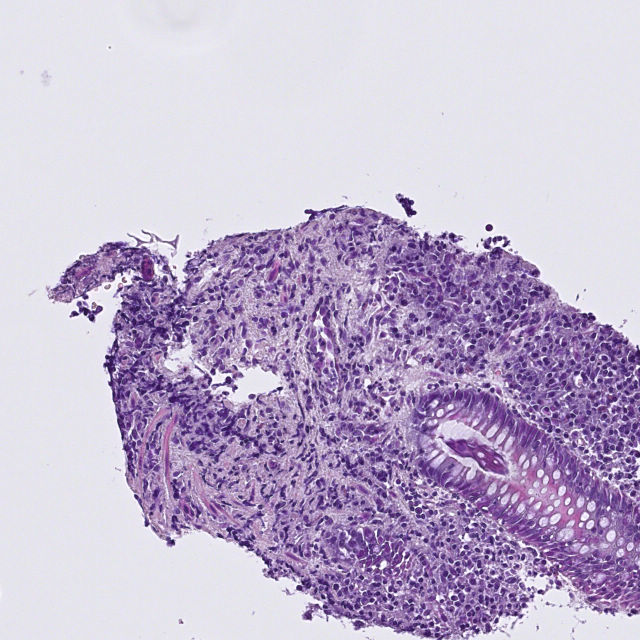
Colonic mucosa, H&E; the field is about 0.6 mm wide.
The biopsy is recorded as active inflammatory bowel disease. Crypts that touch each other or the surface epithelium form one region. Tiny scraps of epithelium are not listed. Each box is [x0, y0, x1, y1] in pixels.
Epithelium makes up about 15% of the tissue, in 1 region, 1 cut by the border.
Epithelium:
[408, 388, 639, 607]